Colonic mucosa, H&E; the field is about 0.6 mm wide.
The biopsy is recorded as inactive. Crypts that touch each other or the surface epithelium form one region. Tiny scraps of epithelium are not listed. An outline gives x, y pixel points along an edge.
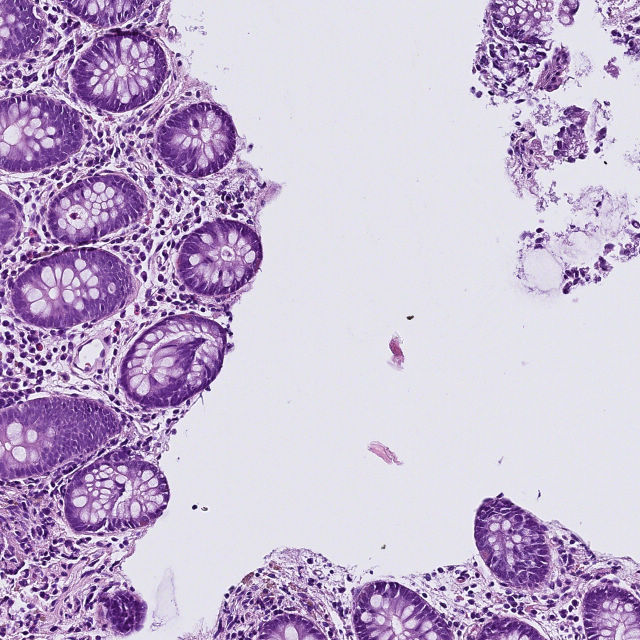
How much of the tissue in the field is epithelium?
About 40%.
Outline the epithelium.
74,109 40,94 0,99 0,170 33,173 76,153 85,130
29,0 0,0 0,60 3,62 21,58 41,43 44,24 36,16
58,0 70,13 101,29 121,24 134,18 143,10 147,1
138,30 106,34 80,56 71,76 86,104 120,114 159,93 169,74 167,57 152,36
214,103 177,110 159,127 159,156 176,174 199,179 217,173 231,161 238,133 230,115
493,0 490,5 493,21 505,36 538,47 544,53 553,53 536,81 531,83 533,90 549,93 563,87 570,77 569,53 565,47 553,45 551,23 554,16 565,27 572,24 580,0 561,0 553,17 554,0
578,106 568,107 559,120 562,125 557,134 553,156 561,164 563,162 572,164 578,159 583,160 589,152 584,129 589,113
0,190 0,248 14,236 19,224 19,217 13,200 7,194
135,284 116,256 84,248 57,253 29,268 16,280 11,301 28,324 67,329 114,314 133,295
147,197 124,176 96,174 56,196 49,206 47,223 65,244 85,245 139,221 146,211
248,225 216,219 206,222 186,238 177,259 177,272 193,293 207,298 225,297 256,275 264,252 260,237
227,328 194,312 162,319 128,350 120,366 119,384 131,400 146,408 178,406 207,389 221,371 230,350
120,421 103,402 77,395 47,396 0,411 0,478 44,475 120,431
161,470 132,457 127,449 108,453 77,472 64,492 68,524 83,535 115,535 154,524 171,497
487,500 474,522 475,543 483,561 496,577 511,586 539,590 552,567 546,529 534,516 507,499
103,602 105,616 115,631 127,635 142,628 146,618 146,605 138,596 128,591 118,591
258,638 327,639 312,621 295,614 283,614 267,622 260,629
356,596 353,624 358,639 454,639 443,615 400,583 378,580
476,639 546,639 534,627 514,617 497,617
587,594 582,605 587,639 639,639 639,600 626,589 611,585 598,586